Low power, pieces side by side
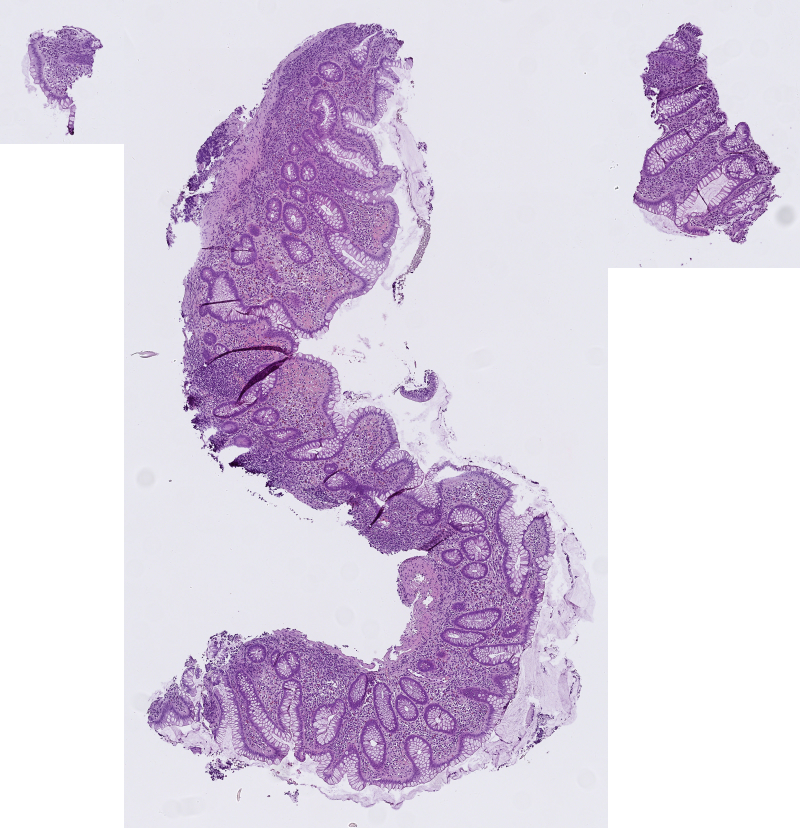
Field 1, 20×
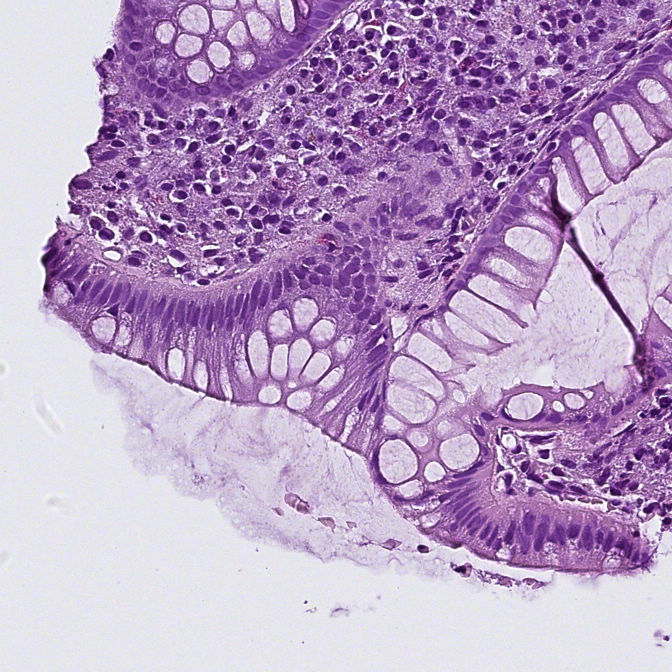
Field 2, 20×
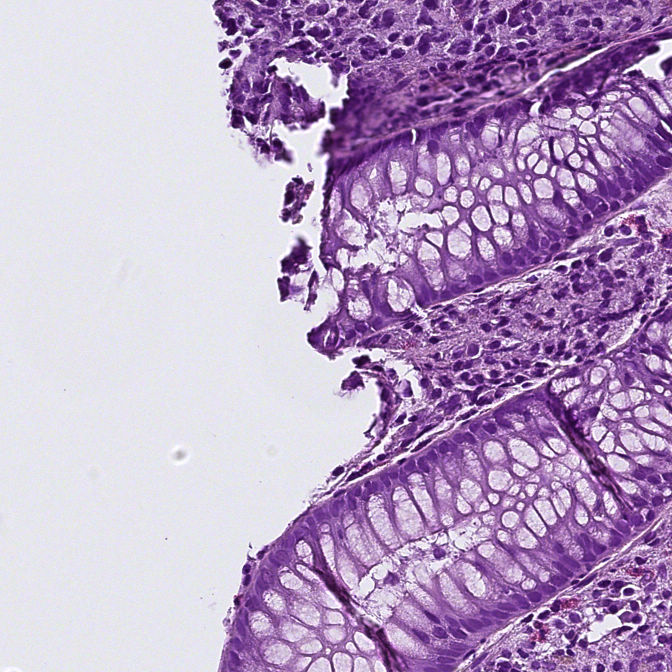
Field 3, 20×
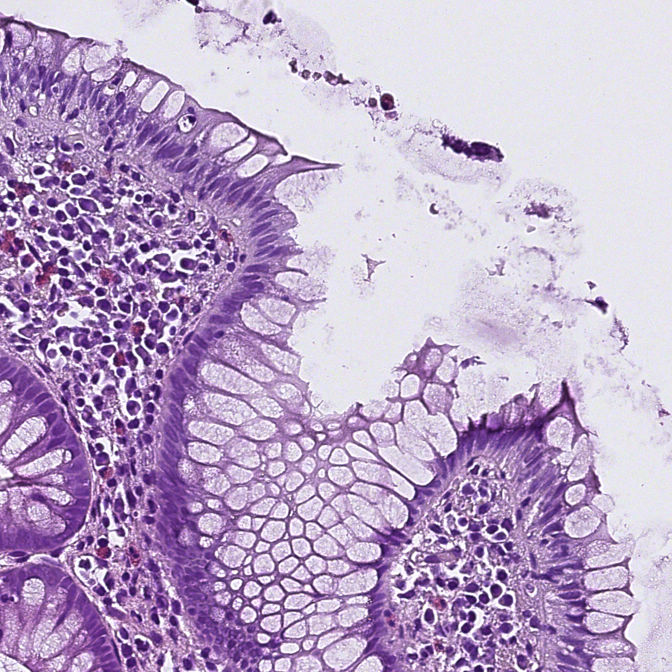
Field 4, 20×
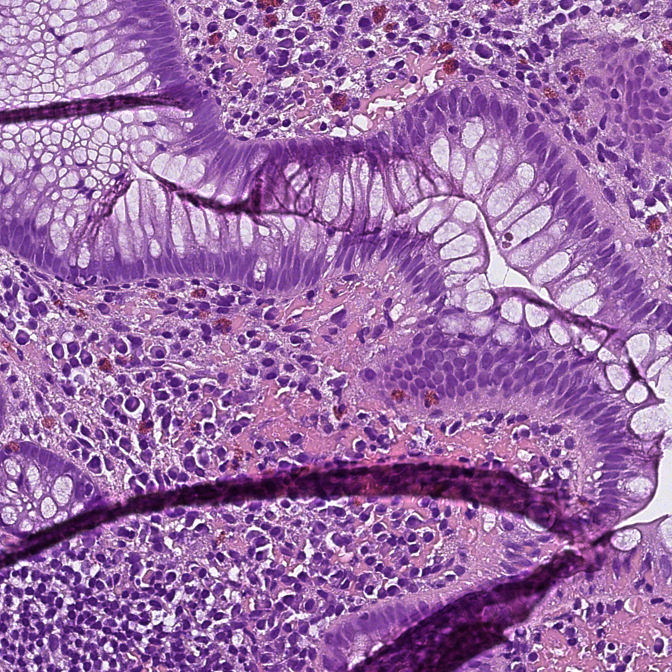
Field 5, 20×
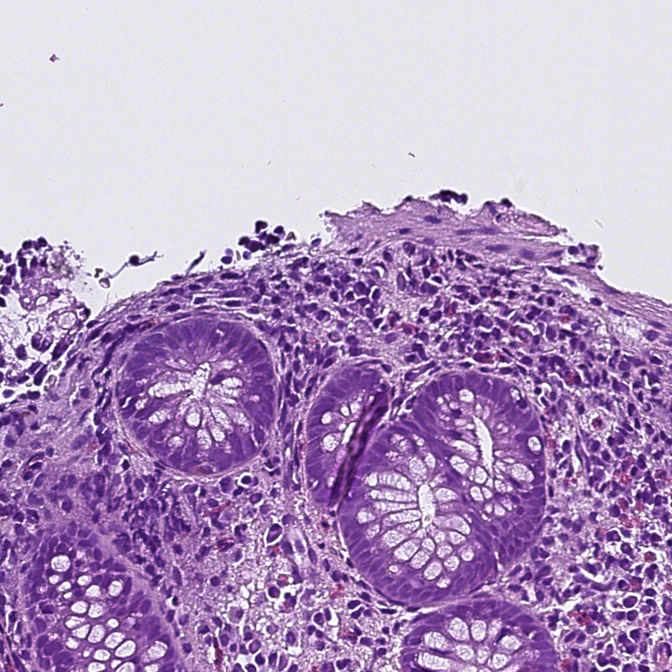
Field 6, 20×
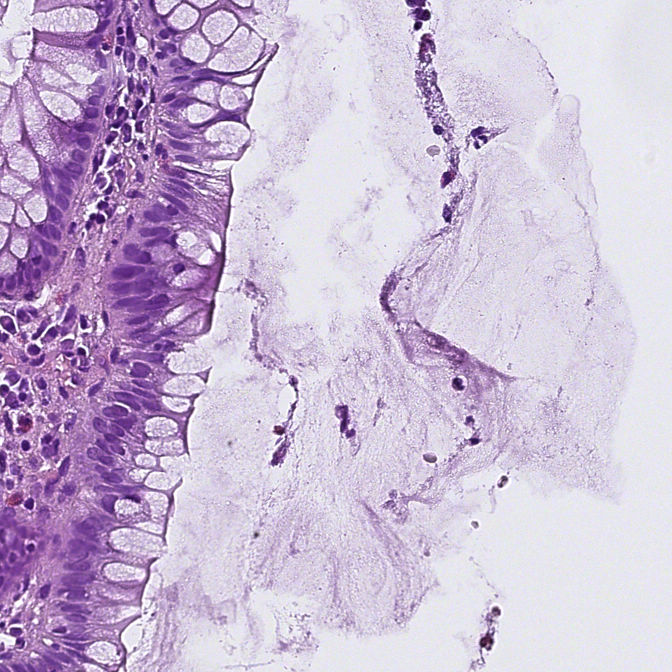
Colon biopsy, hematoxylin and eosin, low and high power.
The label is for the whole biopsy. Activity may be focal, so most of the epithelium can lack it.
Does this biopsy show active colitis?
Colonic mucosa without active inflammation.